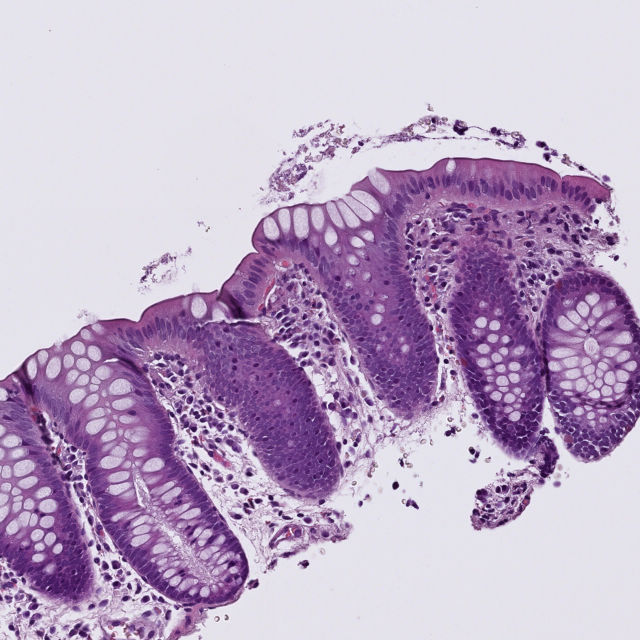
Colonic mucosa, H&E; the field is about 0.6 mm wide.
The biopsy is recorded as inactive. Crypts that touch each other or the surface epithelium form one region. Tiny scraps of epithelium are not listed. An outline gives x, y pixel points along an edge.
Epithelium:
608,189 585,176 492,158 378,168 349,190 373,202 368,217 342,198 282,206 259,222 253,249 219,290 161,301 137,320 97,319 37,351 0,380 0,555 55,603 79,604 93,593 96,573 78,511 40,443 38,424 47,414 82,451 97,514 134,570 179,603 232,603 250,572 246,553 176,455 148,355 188,356 214,398 239,418 267,475 302,498 323,499 343,468 314,385 261,321 277,271 294,263 314,279 378,399 411,421 435,393 440,361 408,266 407,223 452,200 508,210 563,203 590,216
466,239 455,259 449,326 468,393 492,437 510,457 529,460 547,398 574,457 607,456 639,418 639,321 626,295 598,271 566,274 549,293 536,341 502,253 481,238
Epithelium makes up about 60% of the tissue, in 2 regions, 2 cut by the border.